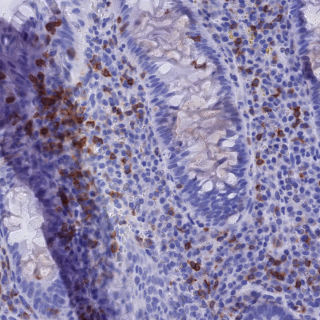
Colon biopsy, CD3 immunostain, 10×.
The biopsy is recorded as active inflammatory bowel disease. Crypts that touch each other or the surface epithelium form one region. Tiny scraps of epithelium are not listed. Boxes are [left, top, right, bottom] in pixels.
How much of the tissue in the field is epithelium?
About 35%.
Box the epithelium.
[0, 0, 92, 130]
[113, 0, 250, 225]
[291, 0, 319, 135]
[0, 163, 72, 318]
[244, 302, 297, 319]